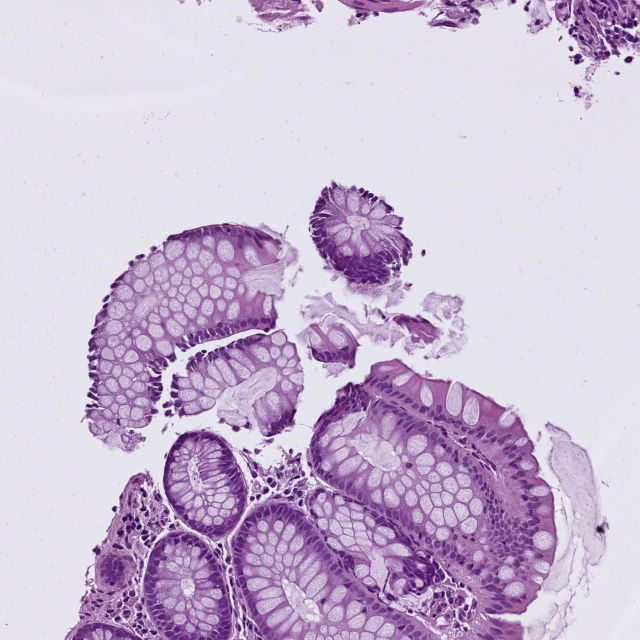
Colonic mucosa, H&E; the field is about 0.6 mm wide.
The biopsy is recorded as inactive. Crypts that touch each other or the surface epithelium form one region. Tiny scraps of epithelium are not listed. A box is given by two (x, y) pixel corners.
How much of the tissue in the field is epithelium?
About 65%.
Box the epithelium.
(84, 223)-(303, 453)
(310, 184)-(412, 297)
(232, 358)-(559, 639)
(301, 322)-(360, 365)
(393, 315)-(437, 342)
(163, 430)-(249, 539)
(72, 621)-(142, 639)
(96, 553)-(132, 592)
(143, 532)-(233, 639)